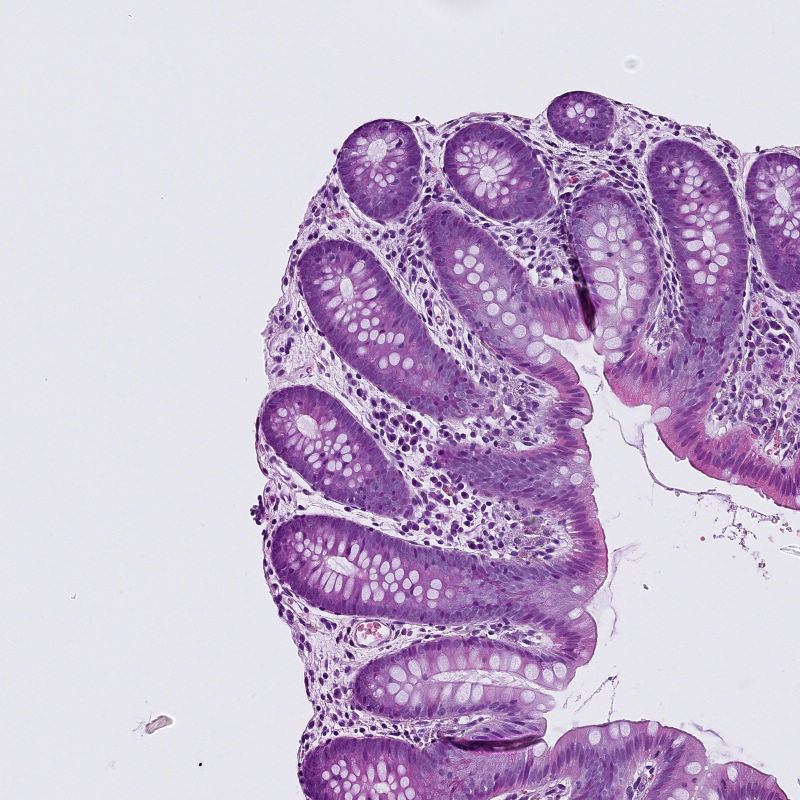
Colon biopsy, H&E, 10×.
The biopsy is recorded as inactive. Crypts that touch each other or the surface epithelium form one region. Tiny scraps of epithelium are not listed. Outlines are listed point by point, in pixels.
Epithelium:
377,119 346,140 337,169 352,202 368,217 389,221 407,210 418,192 422,153 405,123
447,144 444,170 449,181 486,216 497,221 531,221 551,208 553,198 545,170 529,147 502,126 475,123
551,103 547,118 561,138 589,147 598,146 609,138 616,115 608,100 597,93 572,91
697,145 667,140 646,166 683,293 680,335 664,353 644,346 662,279 658,250 640,210 621,191 593,186 575,204 568,224 573,282 559,288 536,285 456,211 439,207 425,218 429,259 463,321 490,350 555,392 544,420 545,445 508,452 463,445 443,451 442,462 484,497 523,502 555,517 570,546 548,561 487,559 310,514 274,533 272,564 281,580 326,612 429,626 503,620 531,627 551,644 534,649 449,636 372,660 352,687 372,714 397,721 490,720 464,737 426,747 385,737 321,745 302,769 310,798 490,799 569,780 569,799 621,799 636,771 654,764 645,799 790,799 766,773 739,761 712,763 694,736 653,721 574,728 536,752 546,742 544,714 554,707 546,691 564,690 592,659 598,631 589,605 609,569 584,432 592,401 573,364 544,335 580,343 593,338 606,380 623,403 667,411 660,436 678,458 799,511 799,451 784,465 765,457 742,430 707,429 743,318 750,250 731,183
304,253 298,264 304,298 342,360 423,415 460,421 490,410 482,390 434,341 372,252 353,241 328,239
770,153 761,156 750,168 745,198 767,273 780,288 799,291 799,158 793,154
272,395 261,416 263,434 308,484 332,500 393,518 407,510 411,493 402,474 337,398 311,385 283,388
Epithelium makes up about 65% of the tissue, in 7 regions, 2 cut by the border.